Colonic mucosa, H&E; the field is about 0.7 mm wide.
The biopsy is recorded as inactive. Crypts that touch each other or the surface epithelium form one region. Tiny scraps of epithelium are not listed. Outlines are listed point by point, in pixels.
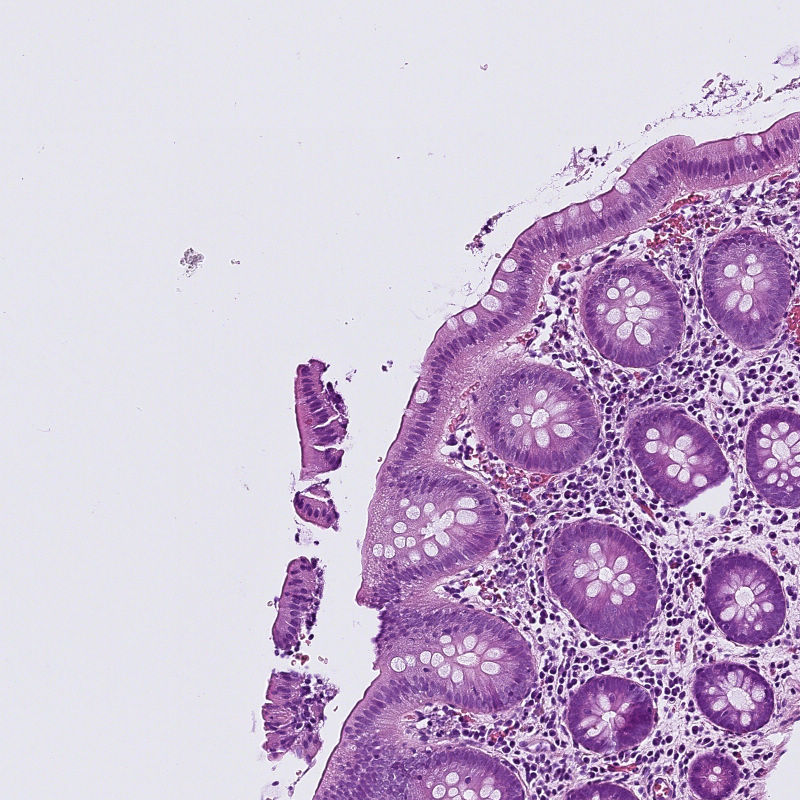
Epithelium:
799,112 757,133 703,144 677,135 653,145 609,191 524,231 485,295 438,330 369,506 357,600 380,613 372,640 380,673 345,721 313,799 525,799 518,778 489,755 467,748 414,754 398,731 403,715 427,704 481,715 506,711 524,699 536,670 528,642 509,624 429,598 435,584 483,561 506,525 479,480 436,457 451,402 474,358 528,324 557,260 636,230 681,191 735,187 799,159; excluding 452,512 454,515 453,521 443,530 449,538 446,545 441,544 435,535 427,537 422,532 423,529 433,524 434,516 441,517 444,514
740,228 705,254 702,292 721,329 737,344 757,349 778,332 792,294 791,268 774,239
317,359 302,364 297,369 294,382 302,480 314,479 341,466 344,453 336,446 347,430 346,423 325,392 322,375 326,367
490,378 473,396 473,423 500,458 530,472 556,474 594,452 601,426 573,376 529,362
628,259 597,271 585,282 581,318 588,339 603,356 621,366 641,369 677,348 686,318 680,297 666,276 644,262
295,494 293,505 300,518 325,529 337,526 340,516 330,500 324,501 311,497 304,492 297,492
650,409 630,423 627,442 654,493 682,506 721,484 730,468 709,432 679,410
774,407 750,426 746,469 766,501 793,509 799,506 799,414
304,557 290,564 278,600 278,611 271,626 275,654 289,649 296,642 313,599 316,567
568,524 546,557 552,592 596,635 616,640 636,634 651,619 658,601 656,567 642,546 615,526 588,521
730,554 712,565 705,603 728,639 745,646 761,645 778,633 788,603 775,571 757,556
282,672 271,680 266,695 263,719 267,739 264,749 271,760 279,760 290,752 312,767 323,745 319,724 327,718 324,709 339,691 334,687 320,691 312,702 302,730 299,731 299,687 303,679 298,672
631,680 594,677 572,696 566,722 583,747 600,754 616,752 649,735 655,720 653,703
700,756 689,773 692,790 703,799 728,798 740,781 741,774 737,765 728,756 717,752
698,671 693,695 708,720 740,735 759,730 770,721 775,694 759,672 732,661 720,661
565,799 639,799 624,787 608,782 591,782 572,790
Epithelium makes up about 55% of the tissue, in 16 regions, 4 cut by the border.